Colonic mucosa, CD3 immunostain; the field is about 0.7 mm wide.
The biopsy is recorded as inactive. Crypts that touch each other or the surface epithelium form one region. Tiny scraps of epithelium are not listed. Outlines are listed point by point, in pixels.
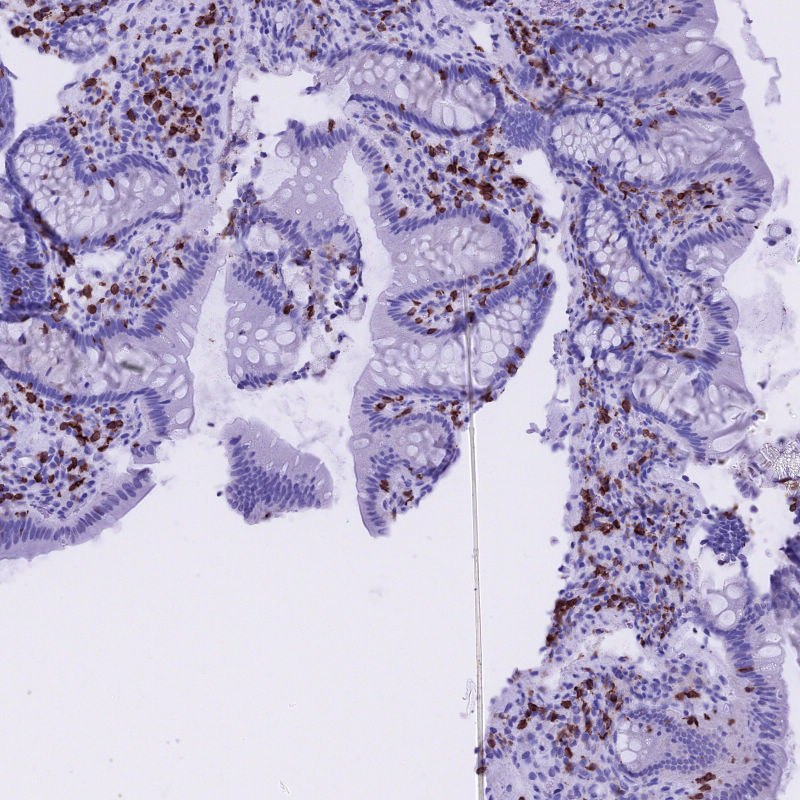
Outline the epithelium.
(553, 272) (530, 262) (508, 287) (453, 325) (422, 319) (416, 311) (428, 296) (472, 287) (511, 264) (516, 241) (507, 221) (477, 203) (435, 213) (408, 207) (384, 153) (355, 124) (332, 120) (306, 126) (290, 118) (273, 135) (280, 140) (276, 154) (294, 174) (249, 206) (245, 227) (234, 236) (181, 238) (170, 254) (167, 277) (131, 324) (113, 315) (81, 334) (42, 313) (44, 262) (25, 213) (56, 244) (93, 250) (113, 246) (156, 221) (178, 219) (184, 194) (159, 163) (134, 154) (96, 167) (62, 129) (32, 128) (12, 146) (0, 176) (5, 303) (0, 371) (72, 404) (138, 401) (146, 432) (131, 449) (126, 473) (78, 517) (57, 523) (22, 512) (0, 515) (0, 559) (92, 539) (150, 489) (150, 465) (161, 445) (188, 430) (193, 419) (186, 358) (203, 303) (223, 266) (225, 358) (233, 381) (241, 388) (262, 388) (295, 363) (310, 333) (312, 310) (343, 267) (354, 274) (364, 268) (358, 230) (334, 185) (349, 154) (368, 177) (371, 216) (392, 268) (372, 315) (374, 355) (354, 391) (350, 419) (358, 504) (372, 535) (388, 533) (381, 503) (396, 471) (430, 479) (457, 458) (445, 419) (390, 410) (387, 404) (412, 395) (472, 397) (499, 387) (521, 364) (556, 289)
(0, 58) (0, 150) (11, 137) (14, 129) (11, 88)
(100, 20) (92, 17) (63, 20) (55, 28) (53, 40) (74, 61) (85, 61) (102, 54) (108, 45) (108, 32)
(333, 52) (313, 78) (316, 90) (347, 82) (352, 102) (372, 102) (437, 134) (497, 133) (509, 149) (540, 149) (556, 166) (600, 176) (618, 187) (663, 188) (702, 178) (729, 185) (728, 212) (682, 241) (666, 259) (667, 270) (688, 281) (702, 303) (705, 331) (699, 347) (676, 356) (640, 354) (626, 320) (598, 313) (578, 323) (569, 347) (579, 366) (615, 385) (631, 406) (672, 429) (697, 459) (710, 464) (738, 456) (741, 465) (735, 473) (741, 492) (758, 495) (753, 482) (769, 474) (765, 458) (741, 438) (742, 409) (752, 398) (736, 336) (738, 310) (723, 282) (727, 268) (771, 207) (773, 179) (753, 138) (739, 68) (713, 36) (713, 1) (671, 0) (666, 23) (610, 36) (571, 30) (552, 42) (546, 78) (582, 81) (592, 91) (634, 100) (694, 87) (714, 105) (708, 111) (667, 111) (633, 127) (601, 107) (546, 114) (530, 104) (508, 105) (494, 80) (480, 69) (442, 64) (420, 52) (384, 44)
(587, 191) (580, 201) (577, 230) (586, 265) (616, 306) (657, 312) (666, 301) (663, 282) (642, 258) (618, 207)
(225, 429) (231, 477) (226, 496) (246, 520) (258, 522) (287, 511) (332, 504) (329, 472) (316, 458) (293, 449) (255, 422) (239, 419)
(799, 497) (791, 522) (796, 531) (779, 543) (786, 566) (772, 578) (770, 594) (761, 603) (747, 572) (751, 550) (746, 545) (746, 524) (730, 510) (710, 523) (699, 546) (711, 551) (718, 565) (737, 565) (738, 574) (720, 589) (708, 582) (695, 587) (687, 608) (697, 624) (722, 641) (736, 695) (695, 716) (649, 708) (621, 715) (608, 746) (619, 770) (634, 777) (676, 779) (705, 771) (714, 774) (715, 787) (694, 799) (775, 798) (786, 765) (785, 653) (764, 655) (761, 650) (781, 649) (789, 641) (799, 662)
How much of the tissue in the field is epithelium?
About 50%.